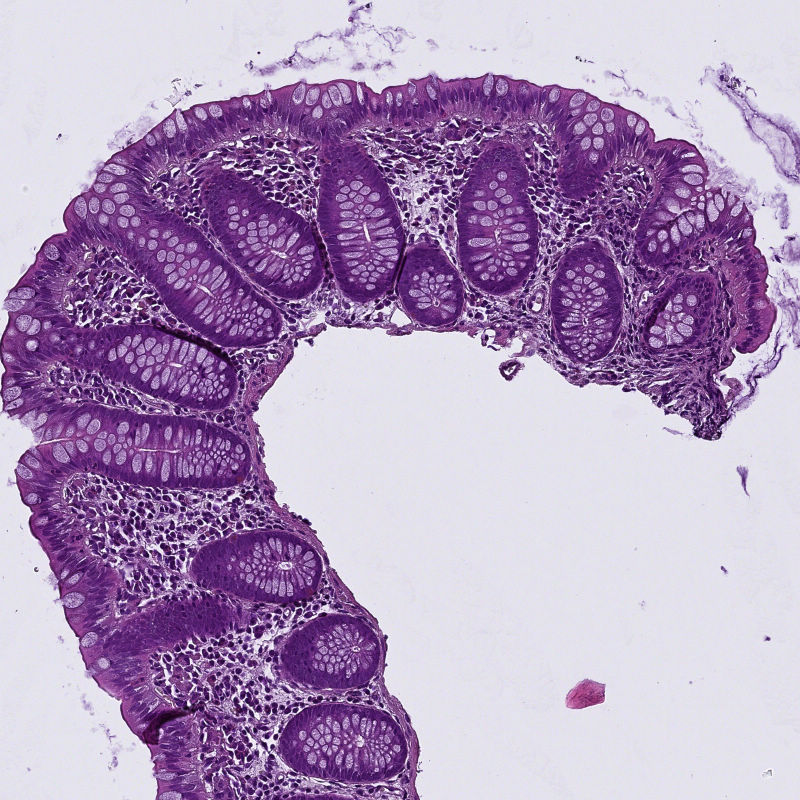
Colon biopsy, H&E, 10×.
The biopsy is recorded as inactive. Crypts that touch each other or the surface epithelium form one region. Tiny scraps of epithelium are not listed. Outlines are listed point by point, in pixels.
Epithelium:
695,146 658,138 643,116 582,89 507,75 430,75 379,92 350,79 302,80 177,109 97,170 93,184 66,209 65,230 43,244 5,300 0,394 5,410 24,425 33,423 41,439 16,467 29,526 48,557 88,670 150,751 155,799 210,797 194,723 152,686 150,654 223,633 233,614 208,597 118,618 118,575 89,552 83,528 65,504 65,485 76,473 98,473 136,486 216,491 251,477 252,453 237,434 200,419 64,402 50,386 48,370 70,363 158,399 215,411 238,388 235,365 215,345 262,347 279,336 283,322 198,228 149,192 152,178 239,134 284,130 319,149 317,216 343,293 366,303 397,283 412,318 443,328 464,310 460,276 440,249 406,250 407,234 383,175 347,138 366,126 411,129 455,116 545,125 562,149 558,180 567,196 590,194 615,162 634,161 653,177 654,192 635,233 635,247 650,266 663,267 702,240 718,243 737,308 732,345 750,354 767,342 777,318 769,268 751,213 712,184; excluding 65,289 88,253 110,248 123,255 157,289 168,308 202,336 159,323 78,327 65,314
208,168 201,179 201,194 212,230 230,256 255,282 276,295 299,300 311,294 324,273 325,254 317,233 301,216 268,199 236,172 219,166
495,141 478,159 462,190 457,251 471,282 502,296 519,288 534,269 540,224 518,148
598,243 571,249 558,266 550,289 558,346 564,355 583,365 610,353 623,322 620,275 606,249
710,276 699,272 679,276 655,301 642,330 646,352 669,356 692,348 702,339 718,293
190,568 193,580 204,589 287,607 317,592 324,564 319,549 299,536 257,530 205,546
282,649 284,674 318,689 344,690 366,683 376,674 383,656 373,629 359,616 328,614 311,621
279,743 283,759 296,771 352,784 392,778 404,768 409,751 404,732 388,714 345,703 311,706 299,713
Epithelium makes up about 55% of the tissue, in 8 regions, 1 cut by the border.